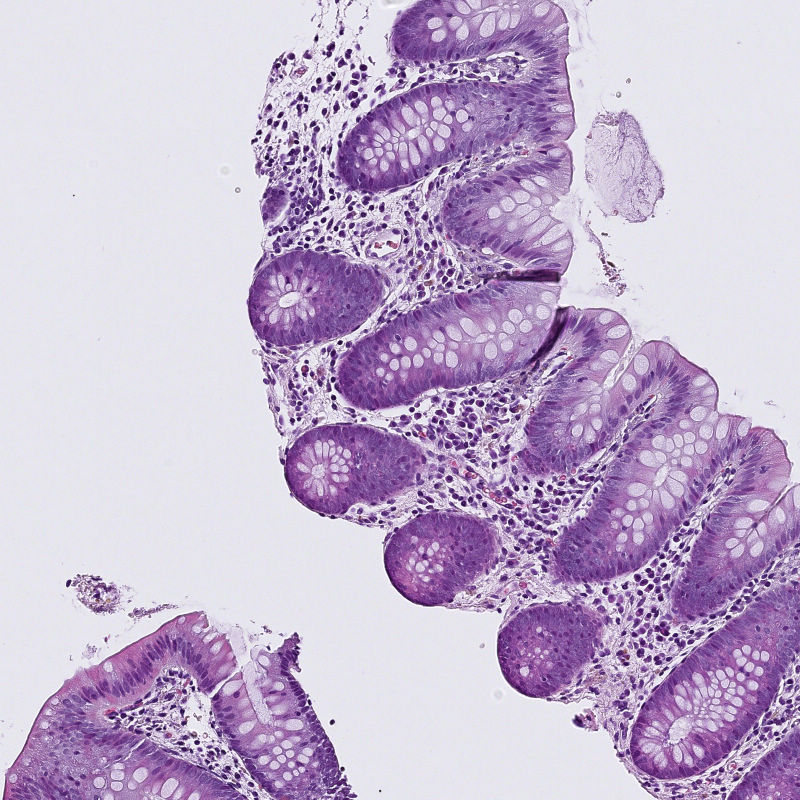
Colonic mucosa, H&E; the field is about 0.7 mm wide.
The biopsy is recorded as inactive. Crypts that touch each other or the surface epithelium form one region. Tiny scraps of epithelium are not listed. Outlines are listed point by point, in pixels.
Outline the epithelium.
421,0 393,28 393,48 402,59 455,62 516,52 530,70 518,83 430,83 395,96 347,136 337,171 352,189 379,193 410,185 446,163 525,142 527,157 454,187 441,210 455,240 523,269 501,273 477,291 419,306 365,337 345,355 338,390 357,408 385,410 431,390 528,369 568,342 569,363 546,384 524,429 519,463 532,478 573,472 613,439 639,401 661,393 651,419 612,462 592,507 564,531 552,574 577,586 640,569 714,488 724,466 736,461 732,486 704,523 672,595 680,618 702,617 799,540 799,483 773,488 790,473 784,445 772,430 720,413 714,378 661,341 644,344 605,389 633,338 630,326 607,308 558,304 575,245 572,231 562,231 563,220 552,214 570,192 574,169 566,142 576,120 563,10 550,0
247,307 263,340 280,347 316,344 364,323 385,289 368,266 325,252 295,250 257,275
284,463 286,483 298,501 337,515 355,504 400,494 412,484 422,456 404,437 366,425 331,424 301,436
333,745 292,673 300,654 298,634 256,659 262,674 255,684 271,719 264,722 230,642 205,616 192,612 66,681 35,719 5,775 2,799 248,799 230,783 101,717 104,707 140,697 169,666 196,679 230,748 272,797 351,799
488,523 450,512 419,515 396,531 384,553 391,583 420,606 451,602 489,568 497,535
597,615 558,604 519,613 497,640 498,662 507,682 535,699 547,698 568,686 600,644 604,626
799,584 760,596 655,690 630,735 641,771 665,781 693,777 744,738 799,652
799,729 770,751 728,799 799,799
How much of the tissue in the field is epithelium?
About 60%.